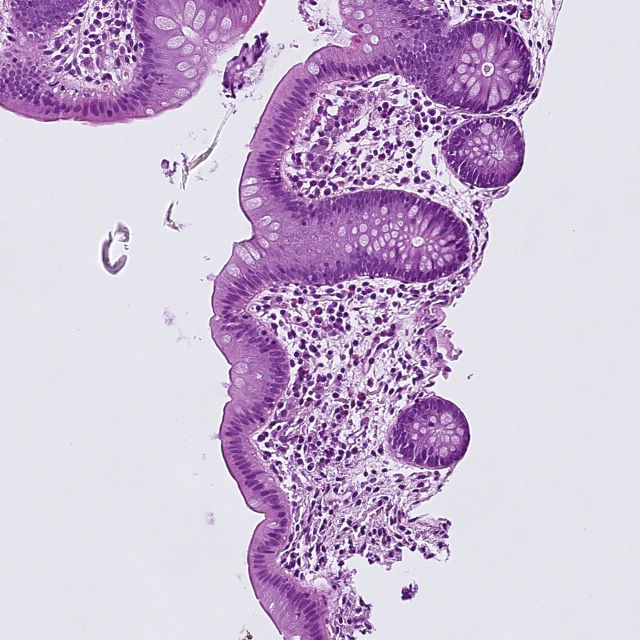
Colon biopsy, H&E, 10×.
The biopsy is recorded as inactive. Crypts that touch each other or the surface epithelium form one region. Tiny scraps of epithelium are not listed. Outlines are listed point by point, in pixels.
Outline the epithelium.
(0, 106) (41, 122) (93, 125) (179, 108) (201, 88) (213, 55) (250, 29) (266, 0) (136, 0) (141, 54) (130, 79) (111, 90) (74, 92) (55, 77) (47, 43) (88, 0) (9, 0) (15, 28) (0, 53)
(500, 22) (450, 26) (418, 0) (338, 0) (349, 43) (322, 46) (293, 67) (251, 141) (238, 188) (251, 236) (235, 245) (216, 278) (210, 326) (230, 366) (230, 400) (219, 430) (223, 457) (248, 507) (264, 515) (249, 543) (249, 578) (284, 639) (331, 639) (329, 605) (279, 562) (291, 537) (291, 511) (254, 436) (285, 392) (290, 362) (279, 340) (250, 313) (250, 303) (271, 286) (294, 283) (331, 286) (369, 277) (423, 284) (455, 273) (471, 249) (467, 227) (451, 210) (410, 192) (372, 188) (300, 199) (283, 176) (288, 148) (333, 82) (395, 75) (436, 103) (465, 112) (512, 106) (528, 85) (533, 57) (522, 37)
(266, 33) (257, 36) (251, 45) (244, 43) (239, 53) (228, 63) (222, 76) (222, 86) (230, 98) (235, 98) (237, 91) (242, 90) (253, 83) (251, 78) (247, 75) (247, 72) (252, 69) (269, 50) (268, 35)
(511, 120) (474, 120) (452, 134) (443, 153) (458, 179) (482, 189) (497, 189) (517, 177) (524, 164) (525, 139)
(417, 401) (399, 415) (387, 444) (396, 460) (413, 467) (439, 470) (463, 458) (471, 434) (464, 414) (455, 404) (441, 397)
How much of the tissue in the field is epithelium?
About 50%.